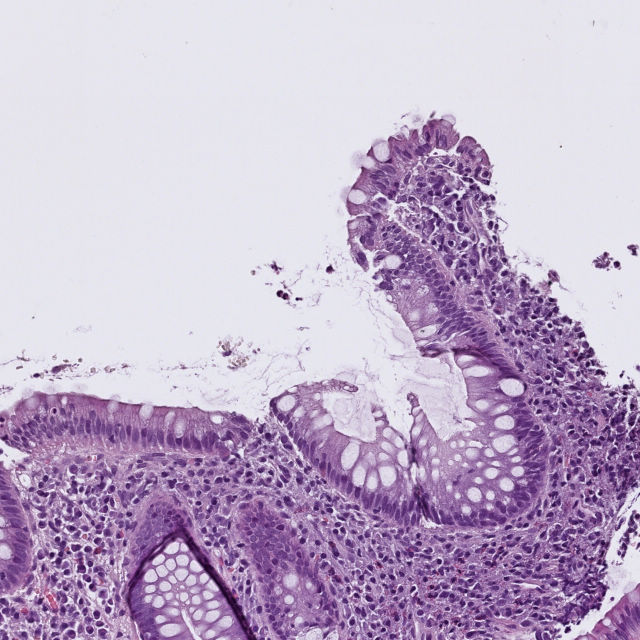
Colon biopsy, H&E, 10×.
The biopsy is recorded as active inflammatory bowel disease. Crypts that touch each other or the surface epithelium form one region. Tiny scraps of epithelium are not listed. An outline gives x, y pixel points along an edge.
Epithelium:
434,119 391,137 383,156 375,147 368,152 371,163 362,167 346,200 348,241 361,262 368,252 374,254 379,287 420,351 430,358 453,358 474,426 444,439 426,416 415,414 405,435 382,415 373,441 355,441 333,420 323,421 330,412 319,383 284,391 270,401 270,410 311,465 370,513 400,527 432,523 476,531 502,525 531,506 544,487 550,449 531,410 527,384 492,325 463,302 427,247 386,220 405,172 429,153 453,148 482,167 490,161 473,136 462,136 451,123
0,460 0,594 25,581 33,544 13,475
0,414 0,440 37,459 64,449 225,456 238,451 253,429 234,411 157,405 146,411 143,403 76,392 36,392
152,498 137,520 124,594 141,638 256,639 186,512 164,496
242,504 236,531 276,638 339,639 340,609 294,529 265,502
639,584 626,593 592,630 575,639 639,639
Epithelium makes up about 40% of the tissue, in 6 regions, 5 cut by the border.